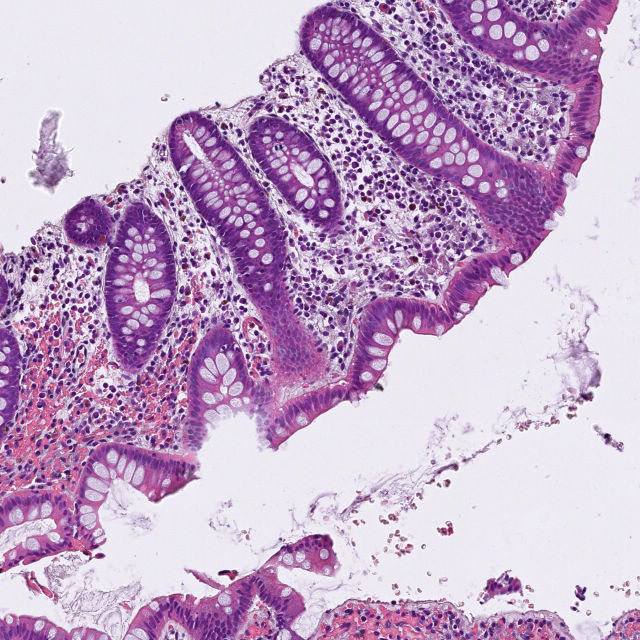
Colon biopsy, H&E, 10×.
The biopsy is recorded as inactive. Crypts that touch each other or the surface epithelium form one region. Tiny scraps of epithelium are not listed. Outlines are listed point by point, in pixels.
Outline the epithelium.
(619, 0) (584, 0) (557, 23) (527, 20) (503, 0) (438, 0) (454, 28) (477, 49) (557, 82) (572, 94) (568, 135) (547, 167) (515, 161) (483, 143) (393, 47) (354, 14) (323, 6) (306, 18) (299, 42) (315, 70) (404, 160) (458, 188) (496, 238) (496, 250) (467, 262) (439, 300) (382, 298) (369, 305) (348, 373) (333, 386) (306, 391) (306, 381) (326, 365) (328, 345) (315, 340) (297, 316) (287, 286) (287, 241) (266, 192) (214, 122) (194, 111) (178, 117) (167, 135) (171, 161) (194, 206) (228, 250) (238, 280) (272, 341) (273, 379) (255, 381) (230, 331) (213, 330) (190, 364) (183, 454) (107, 443) (87, 461) (73, 499) (50, 490) (20, 491) (0, 501) (0, 538) (25, 524) (45, 519) (55, 524) (6, 551) (0, 574) (61, 552) (93, 551) (107, 539) (98, 510) (115, 480) (154, 501) (193, 481) (207, 425) (222, 408) (254, 417) (259, 439) (274, 449) (341, 402) (357, 401) (379, 384) (402, 330) (445, 334) (524, 264) (552, 231) (567, 188) (590, 155) (604, 85) (600, 34) (607, 33)
(256, 120) (247, 140) (268, 179) (290, 206) (317, 227) (336, 227) (343, 215) (341, 186) (315, 142) (276, 116)
(86, 199) (67, 214) (64, 229) (71, 242) (77, 246) (93, 248) (100, 246) (109, 236) (111, 216) (100, 203)
(143, 203) (135, 203) (126, 210) (108, 257) (104, 279) (114, 354) (131, 373) (141, 369) (152, 356) (178, 294) (177, 262) (170, 233) (159, 216)
(6, 329) (0, 329) (0, 445) (14, 418) (21, 388) (21, 350)
(0, 618) (0, 639) (113, 639) (85, 626) (67, 630) (43, 616) (9, 614)
(333, 541) (314, 534) (285, 545) (259, 569) (214, 596) (156, 597) (137, 613) (121, 639) (160, 639) (170, 626) (181, 627) (190, 639) (237, 639) (256, 600) (275, 616) (276, 631) (271, 639) (312, 639) (296, 629) (305, 603) (299, 592) (279, 580) (278, 567) (317, 574) (333, 570) (338, 561)
(521, 581) (517, 577) (511, 576) (508, 571) (505, 571) (497, 578) (490, 578) (483, 588) (483, 599) (487, 602) (495, 596) (512, 593) (521, 594) (523, 592)
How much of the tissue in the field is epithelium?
About 45%.